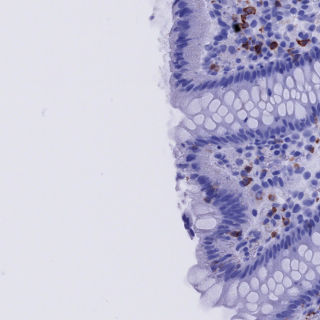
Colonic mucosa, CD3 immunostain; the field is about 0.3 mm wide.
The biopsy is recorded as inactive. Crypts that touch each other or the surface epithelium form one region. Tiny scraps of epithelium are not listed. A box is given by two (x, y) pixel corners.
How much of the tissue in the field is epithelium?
About 60%.
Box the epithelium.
(167, 0)-(319, 319)